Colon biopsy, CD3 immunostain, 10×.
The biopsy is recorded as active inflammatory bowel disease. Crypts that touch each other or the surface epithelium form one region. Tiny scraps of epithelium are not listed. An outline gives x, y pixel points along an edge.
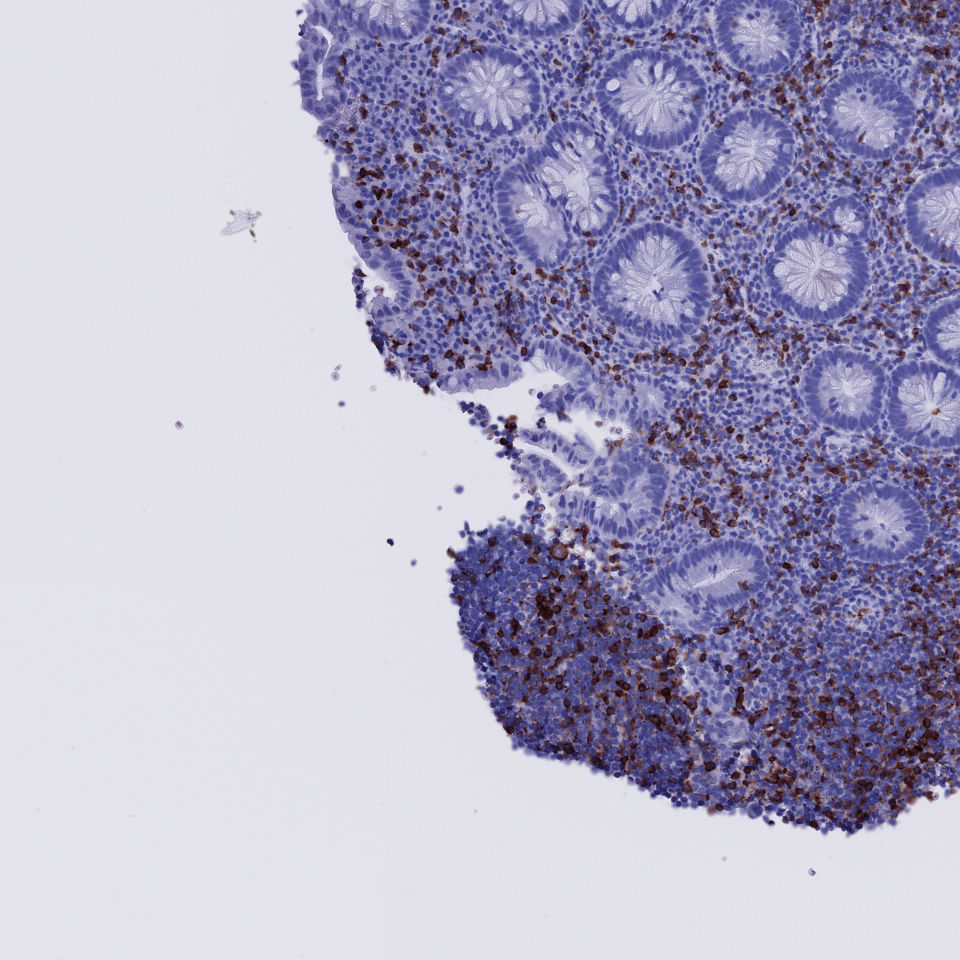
Epithelium:
(299, 108) (317, 121) (336, 114) (347, 98) (339, 57) (350, 31) (412, 40) (431, 21) (431, 0) (305, 0) (295, 59)
(443, 68) (436, 81) (441, 109) (465, 128) (495, 139) (513, 135) (537, 118) (541, 81) (517, 54) (478, 46)
(493, 0) (501, 19) (531, 38) (557, 37) (572, 29) (582, 0)
(580, 122) (554, 126) (495, 187) (505, 232) (541, 269) (561, 265) (577, 236) (604, 236) (618, 214) (615, 167) (602, 137)
(629, 52) (614, 61) (597, 83) (600, 113) (622, 136) (643, 147) (667, 150) (683, 144) (697, 131) (703, 116) (706, 82) (677, 56) (652, 49)
(596, 0) (603, 12) (612, 21) (629, 30) (646, 29) (667, 19) (679, 1)
(769, 112) (737, 111) (706, 139) (699, 154) (700, 170) (714, 192) (723, 198) (752, 202) (767, 195) (790, 171) (795, 154) (793, 134)
(722, 1) (716, 10) (717, 38) (733, 64) (757, 75) (772, 75) (791, 65) (801, 44) (802, 28) (788, 2)
(847, 72) (830, 86) (822, 101) (822, 122) (842, 149) (860, 157) (883, 159) (896, 153) (912, 131) (913, 100) (881, 73)
(343, 174) (330, 185) (335, 218) (361, 265) (379, 280) (363, 312) (369, 320) (385, 321) (405, 310) (414, 297) (414, 284) (403, 254) (396, 253) (357, 214) (355, 204) (362, 189) (353, 175)
(648, 223) (611, 249) (594, 277) (594, 301) (607, 322) (630, 334) (682, 341) (710, 306) (707, 265) (686, 234)
(852, 195) (834, 200) (818, 217) (785, 233) (767, 260) (772, 297) (804, 321) (830, 322) (859, 303) (869, 283) (866, 243) (871, 220)
(959, 166) (925, 177) (915, 185) (905, 204) (907, 230) (915, 245) (933, 259) (959, 266)
(438, 378) (442, 391) (456, 395) (505, 388) (523, 379) (528, 368) (557, 374) (564, 382) (542, 396) (543, 411) (561, 420) (584, 412) (628, 429) (593, 447) (579, 434) (568, 438) (550, 429) (527, 428) (520, 437) (533, 449) (522, 458) (519, 476) (545, 494) (565, 522) (583, 521) (617, 539) (635, 538) (658, 522) (669, 473) (643, 449) (649, 433) (665, 420) (674, 403) (660, 380) (639, 373) (613, 379) (548, 340) (507, 359) (483, 359)
(824, 351) (802, 383) (809, 412) (822, 423) (845, 431) (873, 426) (882, 411) (887, 381) (883, 370) (863, 353) (843, 348)
(897, 369) (887, 392) (889, 418) (898, 436) (930, 449) (959, 446) (959, 375) (932, 362) (911, 362)
(932, 312) (926, 322) (925, 334) (935, 356) (959, 368) (959, 299)
(845, 495) (837, 534) (855, 556) (871, 562) (899, 561) (927, 538) (922, 506) (905, 490) (867, 483)
(762, 549) (735, 538) (703, 545) (660, 569) (642, 593) (660, 620) (688, 634) (702, 633) (723, 611) (744, 606) (768, 579)
Epithelium makes up about 30% of the tissue, in 19 regions, 7 cut by the border.